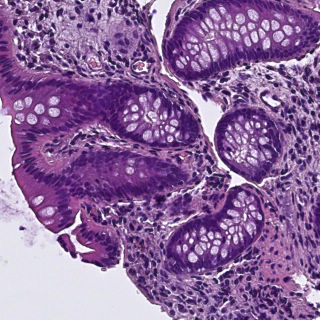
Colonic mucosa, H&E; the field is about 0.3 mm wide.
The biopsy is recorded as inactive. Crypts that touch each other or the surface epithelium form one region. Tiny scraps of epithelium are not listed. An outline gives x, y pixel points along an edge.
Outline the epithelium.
0,0 0,97 11,118 14,176 37,219 57,236 65,251 110,269 120,260 119,238 91,222 78,223 81,204 103,205 170,192 184,184 188,171 167,158 124,148 86,150 71,159 56,160 48,155 48,142 85,127 103,126 148,149 181,151 197,141 200,123 152,86 131,81 83,82 29,71 18,60 15,33 5,0
163,55 171,72 187,82 244,64 298,58 319,41 319,0 309,0 312,8 276,0 206,0 182,18
234,109 218,123 216,150 229,170 257,183 273,171 282,157 282,132 276,120 262,109
262,196 247,185 234,187 217,212 179,227 165,248 168,269 186,277 237,259 263,231 267,216
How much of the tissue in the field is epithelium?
About 45%.